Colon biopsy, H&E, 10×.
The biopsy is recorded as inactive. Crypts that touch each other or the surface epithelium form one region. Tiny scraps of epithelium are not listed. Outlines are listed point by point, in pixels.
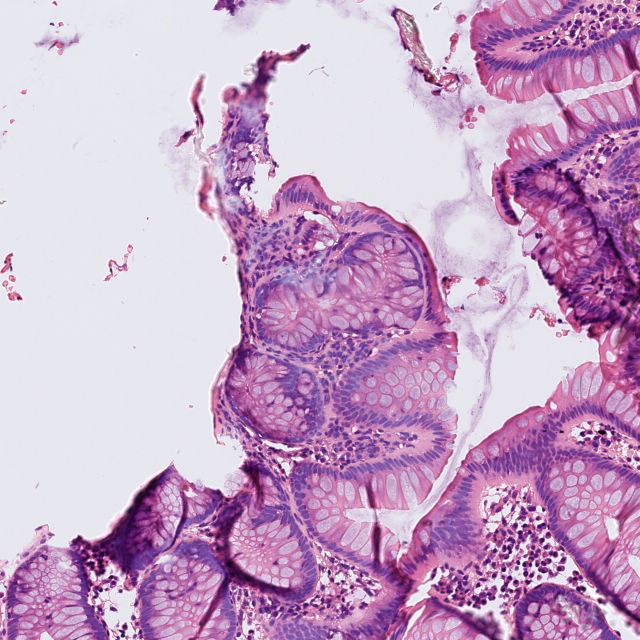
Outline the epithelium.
(639, 25) (587, 46) (524, 56) (517, 45) (554, 29) (590, 0) (507, 0) (471, 24) (470, 46) (488, 93) (519, 103) (549, 93) (561, 105) (565, 138) (552, 124) (515, 129) (492, 192) (504, 220) (515, 226) (525, 217) (533, 220) (540, 270) (568, 322) (598, 343) (599, 361) (581, 365) (543, 406) (512, 417) (472, 448) (409, 542) (394, 542) (393, 533) (377, 524) (355, 531) (346, 513) (403, 508) (408, 489) (423, 499) (453, 454) (453, 411) (439, 395) (415, 396) (406, 386) (433, 366) (448, 374) (458, 360) (435, 270) (409, 227) (377, 207) (334, 201) (312, 176) (293, 177) (275, 194) (277, 214) (310, 211) (327, 223) (307, 227) (297, 274) (257, 290) (260, 341) (300, 357) (330, 340) (413, 330) (350, 369) (334, 388) (332, 409) (364, 430) (412, 430) (417, 443) (346, 468) (303, 461) (291, 470) (289, 488) (312, 537) (366, 569) (381, 594) (345, 624) (297, 617) (280, 622) (273, 639) (501, 639) (491, 624) (433, 596) (414, 606) (407, 602) (437, 565) (461, 565) (482, 553) (484, 496) (515, 483) (533, 488) (556, 541) (598, 592) (639, 626) (639, 576) (630, 556) (639, 560) (639, 473) (564, 442) (583, 423) (606, 422) (639, 445) (639, 305) (619, 306) (600, 294) (607, 276) (639, 262) (639, 202) (602, 216) (567, 168) (602, 140) (639, 128); excluding (632, 76) (631, 82) (623, 88) (611, 90) (608, 92) (603, 92) (600, 94) (593, 93) (587, 98) (578, 99) (573, 103) (567, 105) (562, 103) (560, 94) (564, 91) (586, 89) (589, 87) (598, 86) (603, 83) (614, 83) (620, 81) (629, 75)
(639, 139) (623, 147) (604, 168) (603, 176) (612, 184) (629, 189) (639, 187)
(240, 347) (227, 367) (224, 396) (233, 414) (273, 443) (293, 447) (310, 440) (326, 420) (322, 392) (313, 373) (287, 358) (253, 346)
(279, 474) (248, 462) (226, 495) (169, 467) (138, 494) (103, 548) (126, 574) (148, 571) (137, 590) (143, 639) (237, 639) (233, 585) (293, 603) (312, 595) (318, 562)
(76, 544) (44, 546) (15, 571) (6, 594) (7, 639) (41, 639) (44, 632) (52, 639) (110, 639) (90, 603) (88, 562)
(513, 615) (516, 639) (621, 639) (596, 605) (559, 584) (545, 583) (527, 592)
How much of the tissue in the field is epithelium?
About 60%.